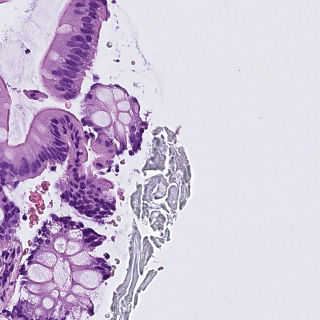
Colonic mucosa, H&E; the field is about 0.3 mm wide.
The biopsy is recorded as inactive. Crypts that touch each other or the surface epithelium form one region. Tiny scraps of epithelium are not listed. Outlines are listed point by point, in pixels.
Epithelium:
107,0 71,0 40,65 47,92 23,91 35,100 50,95 64,107 40,111 21,143 9,142 12,103 0,72 0,249 13,240 21,221 7,189 57,165 67,165 57,184 60,198 77,213 98,222 116,208 114,187 104,172 125,151 140,148 149,126 140,115 140,104 118,84 96,83 83,99 81,116 70,111 92,69 102,23 110,14
101,236 80,221 53,214 18,270 19,289 26,296 3,310 0,319 67,319 91,312 92,288 81,276 96,274 101,285 112,275 108,255 94,254
Epithelium makes up about 55% of the tissue, in 2 regions, 2 cut by the border.